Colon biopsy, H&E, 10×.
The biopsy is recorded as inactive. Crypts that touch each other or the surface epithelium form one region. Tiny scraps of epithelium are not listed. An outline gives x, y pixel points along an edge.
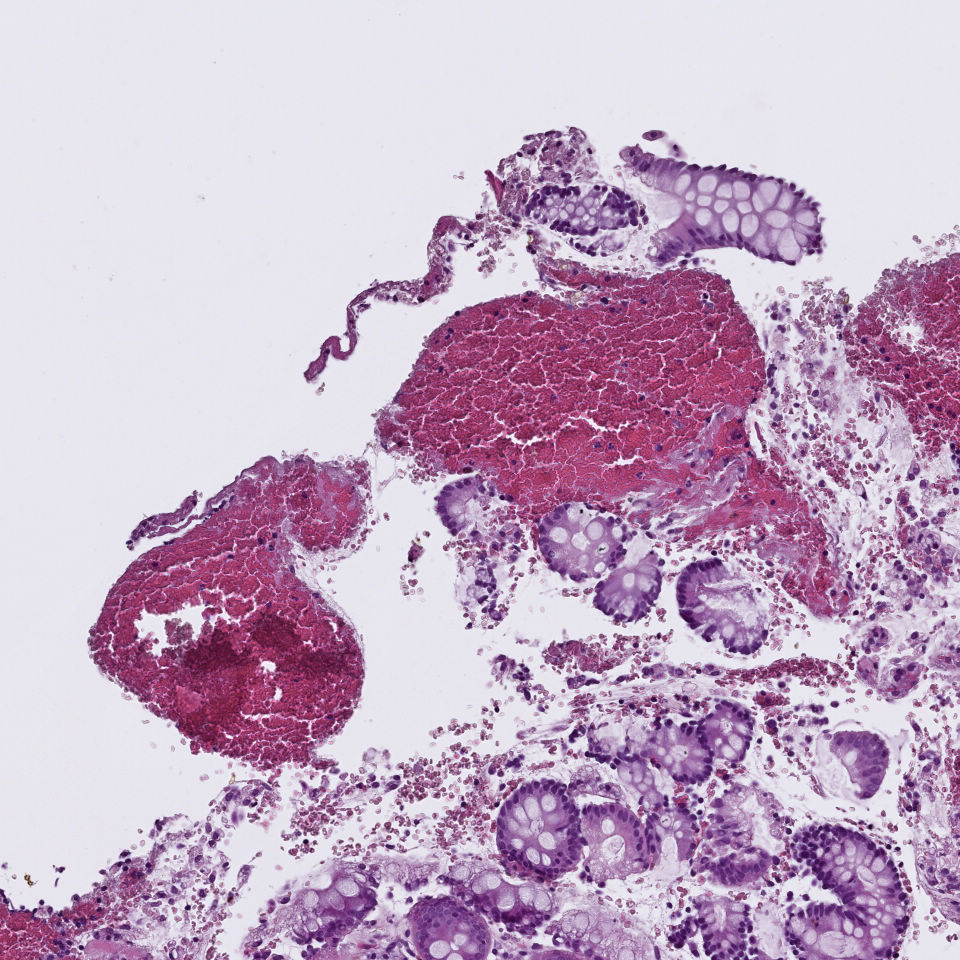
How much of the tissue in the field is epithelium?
About 20%.
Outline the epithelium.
523,210 525,217 558,232 568,246 592,258 622,253 618,233 634,224 639,214 632,198 615,187 583,192 578,187 546,186
621,152 625,168 679,209 673,222 651,238 647,258 657,266 683,254 723,248 794,266 821,245 820,204 793,181 724,164 690,164 638,145
473,476 446,485 436,498 436,511 452,535 478,542 483,538 483,534 473,525 471,505 490,500 496,491 482,477
554,506 534,532 549,569 574,582 596,580 594,604 616,623 644,618 662,589 657,556 650,552 627,563 631,537 619,518 592,516 573,503
691,563 682,571 676,585 676,600 683,620 707,642 720,640 724,648 738,655 755,653 769,634 763,619 758,617 748,624 734,610 716,605 719,602 736,604 740,597 748,599 752,594 746,587 734,584 736,575 720,559
750,711 723,700 698,720 667,720 637,743 619,744 590,729 584,754 594,764 578,767 567,784 528,782 502,806 494,824 499,864 457,861 437,877 449,893 415,905 412,938 420,955 485,959 492,943 488,916 523,932 547,923 545,933 566,947 530,959 663,959 653,944 601,912 573,908 556,920 561,898 543,885 581,865 580,881 604,888 608,880 654,868 667,839 690,875 729,889 763,878 772,859 754,843 755,815 743,804 754,796 770,834 783,840 792,819 778,815 783,807 756,781 734,783 712,804 698,854 696,817 684,798 665,794 658,784 668,779 679,787 699,785 718,764 732,768 742,762 755,734
841,731 833,737 829,749 844,766 852,783 858,787 856,796 862,800 870,798 883,783 890,762 889,750 874,733
438,865 380,856 371,864 343,865 327,887 305,888 296,895 287,915 287,936 301,946 323,944 319,959 357,959 346,951 340,952 338,944 373,910 380,885 391,880 417,890 429,883
668,939 681,951 687,946 694,957 700,956 702,948 711,959 785,959 772,959 758,948 760,939 748,934 753,924 745,904 709,892 693,901 695,913 684,919
800,829 794,836 798,854 841,904 812,903 790,916 783,934 796,958 890,958 912,912 893,859 850,828
95,944 95,956 98,959 155,959 152,953 143,946 126,945 121,942 100,940